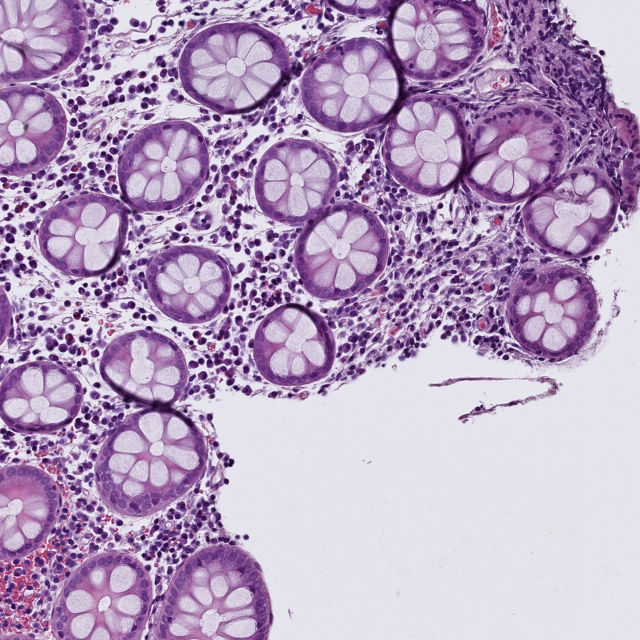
Colonic mucosa, H&E; the field is about 0.6 mm wide.
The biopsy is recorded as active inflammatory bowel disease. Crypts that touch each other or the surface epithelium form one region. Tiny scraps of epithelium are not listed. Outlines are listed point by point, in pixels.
Epithelium:
(49, 93) (30, 87) (0, 90) (1, 174) (28, 174) (45, 166) (63, 147) (68, 120)
(0, 0) (0, 84) (56, 75) (77, 59) (86, 37) (85, 16) (78, 0)
(192, 124) (159, 122) (143, 129) (119, 162) (118, 179) (132, 208) (142, 213) (166, 212) (201, 189) (210, 173) (207, 140)
(245, 22) (222, 23) (204, 30) (187, 45) (179, 63) (186, 92) (199, 103) (228, 116) (264, 108) (281, 94) (292, 76) (283, 41)
(324, 0) (354, 17) (386, 18) (386, 39) (357, 37) (324, 52) (301, 82) (303, 104) (339, 133) (385, 129) (386, 167) (405, 187) (435, 197) (469, 186) (494, 202) (523, 203) (530, 237) (567, 259) (607, 239) (620, 205) (636, 208) (639, 125) (629, 110) (615, 106) (609, 118) (627, 150) (616, 189) (592, 167) (561, 173) (564, 127) (538, 106) (498, 110) (471, 135) (448, 96) (409, 89) (410, 79) (447, 80) (475, 61) (486, 37) (478, 0); excluding (607, 197) (608, 207) (606, 211) (601, 215) (592, 214) (584, 222) (577, 224) (565, 240) (559, 241) (551, 234) (553, 224) (561, 220) (563, 204) (589, 206) (593, 204) (593, 196) (595, 194) (604, 194); excluding (447, 118) (451, 123) (452, 131) (444, 139) (444, 142) (447, 145) (457, 143) (459, 146) (459, 157) (457, 159) (448, 155) (438, 161) (431, 161) (425, 158) (418, 150) (418, 138) (423, 133) (435, 132) (440, 127) (443, 119)
(104, 194) (74, 197) (52, 208) (43, 219) (41, 252) (67, 276) (86, 279) (105, 274) (123, 254) (130, 221) (124, 206); excluding (90, 209) (98, 209) (102, 212) (102, 217) (95, 226) (98, 230) (105, 226) (113, 215) (115, 215) (118, 220) (117, 230) (114, 237) (106, 241) (101, 241) (98, 244) (106, 261) (102, 266) (97, 268) (90, 267) (88, 265) (87, 247) (78, 238) (79, 231) (86, 226) (86, 213)
(177, 246) (152, 261) (147, 271) (149, 295) (173, 320) (188, 325) (212, 320) (223, 310) (232, 290) (227, 264) (212, 250)
(288, 138) (272, 146) (259, 162) (257, 202) (270, 218) (303, 227) (295, 259) (306, 290) (326, 301) (349, 297) (382, 273) (389, 251) (388, 235) (363, 206) (354, 202) (330, 206) (339, 180) (332, 156) (312, 141); excluding (353, 223) (357, 231) (355, 238) (349, 244) (347, 255) (343, 258) (338, 258) (334, 254) (333, 248) (317, 233) (317, 228) (319, 226) (326, 226) (337, 240) (342, 240) (347, 228) (351, 223)
(26, 363) (15, 369) (0, 388) (0, 417) (20, 433) (53, 433) (68, 425) (78, 414) (84, 398) (83, 386) (76, 375) (61, 364); excluding (32, 400) (35, 398) (45, 398) (49, 407) (64, 410) (66, 412) (65, 418) (57, 422) (47, 422) (43, 420) (41, 414) (32, 407)
(0, 286) (0, 345) (4, 341) (13, 321) (13, 311) (9, 300)
(152, 330) (118, 337) (99, 366) (106, 384) (139, 408) (111, 432) (96, 467) (104, 503) (133, 518) (150, 516) (182, 497) (203, 475) (209, 455) (199, 428) (177, 408) (189, 375) (182, 350); excluding (152, 415) (159, 416) (162, 426) (160, 440) (163, 444) (164, 450) (159, 455) (155, 455) (151, 452) (152, 442) (141, 428) (141, 421); excluding (134, 342) (138, 342) (141, 345) (145, 344) (147, 346) (146, 358) (153, 365) (152, 375) (145, 383) (137, 382) (132, 376)
(286, 303) (260, 324) (252, 349) (263, 376) (277, 385) (296, 387) (319, 380) (331, 370) (336, 345) (321, 316) (299, 303); excluding (305, 316) (314, 325) (316, 332) (312, 337) (307, 338) (301, 350) (297, 351) (294, 348) (288, 347) (287, 341) (289, 337) (295, 333) (301, 317)
(525, 270) (507, 308) (513, 335) (535, 355) (557, 360) (573, 355) (588, 342) (598, 321) (592, 284) (569, 267)
(36, 467) (16, 465) (0, 471) (0, 559) (36, 550) (56, 521) (58, 489)
(141, 563) (118, 551) (88, 561) (64, 587) (52, 611) (54, 637) (139, 639) (153, 597)
(257, 562) (228, 546) (192, 557) (172, 581) (154, 639) (268, 639) (273, 610)
Epithelium makes up about 45% of the tissue, in 16 regions, 8 cut by the border.